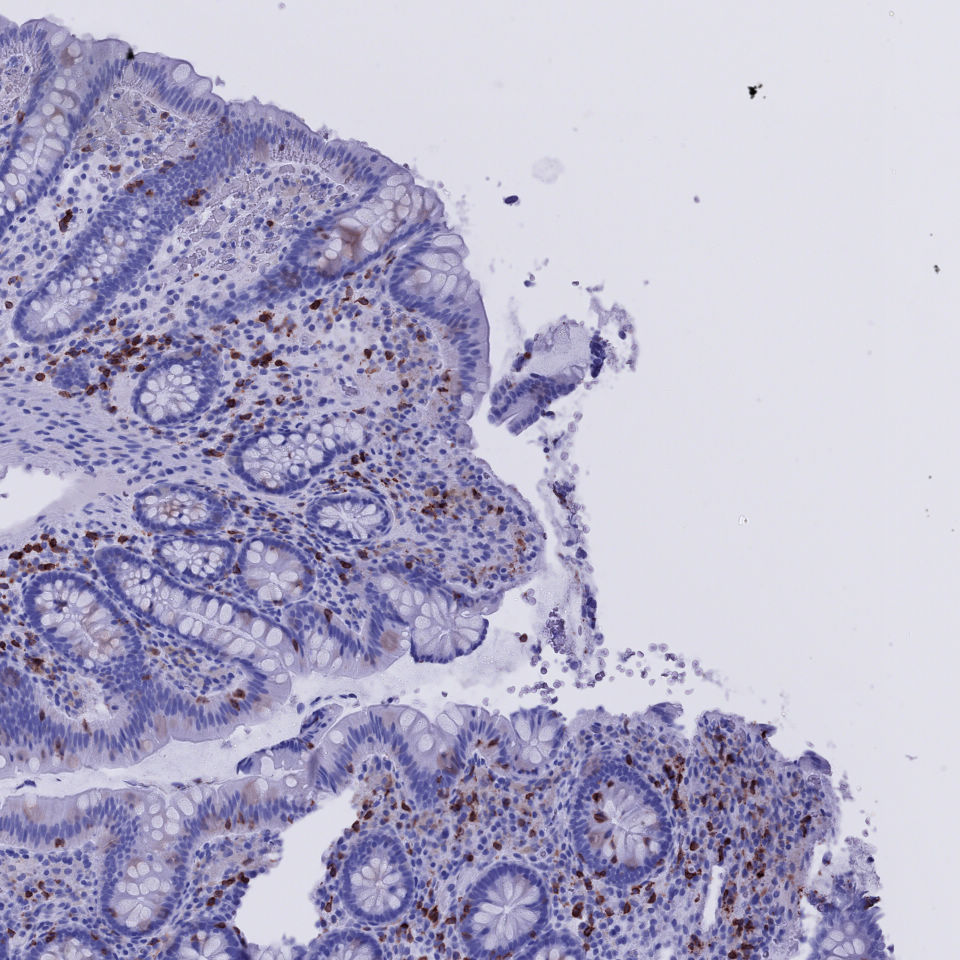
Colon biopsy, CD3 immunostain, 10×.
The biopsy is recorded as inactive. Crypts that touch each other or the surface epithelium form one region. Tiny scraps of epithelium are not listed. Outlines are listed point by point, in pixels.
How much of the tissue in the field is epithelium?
About 45%.
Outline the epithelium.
0,13 0,59 22,54 33,67 0,165 0,240 18,215 47,194 75,138 115,89 136,89 199,129 180,154 129,183 73,237 61,263 17,307 12,328 20,340 50,344 92,322 237,173 276,161 318,168 357,196 304,229 281,262 210,299 210,321 234,322 332,284 412,240 391,271 388,289 396,303 435,327 449,371 436,422 452,443 475,447 470,422 486,397 489,422 517,435 602,371 607,344 594,335 584,354 554,372 491,383 489,320 465,265 466,244 438,193 419,184 407,167 359,141 314,130 271,103 226,100 185,59 137,51 114,37 82,38 45,17 19,24
52,378 54,386 65,391 86,388 89,385 91,373 88,366 83,362 71,361 62,364
219,352 199,347 189,356 168,356 151,366 132,395 136,413 153,426 178,425 200,414 222,386
0,781 129,768 173,741 221,740 265,722 287,701 296,678 365,678 404,655 420,664 451,663 482,645 505,591 469,593 407,561 369,565 361,585 369,618 359,639 334,611 303,599 314,571 295,546 258,535 237,552 217,535 229,516 221,496 184,483 150,486 133,498 132,511 144,529 164,535 154,547 160,565 116,546 102,549 96,564 129,610 235,665 241,681 209,698 176,690 147,661 134,627 101,590 72,573 42,574 24,596 29,622 100,686 109,713 64,717 45,704 28,676 0,658; excluding 178,579 185,578 195,583 212,584 220,580 229,573 233,573 239,588 248,598 254,602 262,604 267,607 279,606 286,603 291,603 292,605 285,610 279,619 277,619 216,593 197,590 182,584
368,435 361,423 348,414 328,414 299,428 256,432 231,452 229,464 254,490 286,496 301,489 337,458 364,445
391,523 388,508 362,493 320,496 306,511 306,518 318,531 354,545 379,539
567,727 561,713 542,705 506,716 452,703 431,718 408,704 384,702 341,718 343,707 327,703 304,718 296,737 243,758 236,765 239,775 218,786 195,780 175,783 167,796 149,788 95,787 64,796 0,799 0,842 40,850 93,839 102,915 119,933 141,938 164,926 175,911 194,853 205,840 288,828 339,796 369,755 390,756 417,803 432,808 447,797 472,751 504,772 535,776 556,757
604,756 580,780 568,825 576,854 589,872 605,883 627,887 664,863 673,844 672,825 663,801 624,762
373,832 352,847 342,870 340,896 354,917 383,924 407,910 414,878 400,841
466,894 459,934 472,957 505,959 530,942 515,959 585,959 578,940 568,933 537,938 549,917 549,896 544,881 527,866 498,864
842,871 822,908 807,959 891,959 876,901 858,872
24,958 116,959 111,949 98,936 79,927 59,928 38,940
161,958 383,959 383,954 374,938 352,929 335,931 309,949 292,938 285,938 279,945 261,946 240,938 219,919 204,918 180,929